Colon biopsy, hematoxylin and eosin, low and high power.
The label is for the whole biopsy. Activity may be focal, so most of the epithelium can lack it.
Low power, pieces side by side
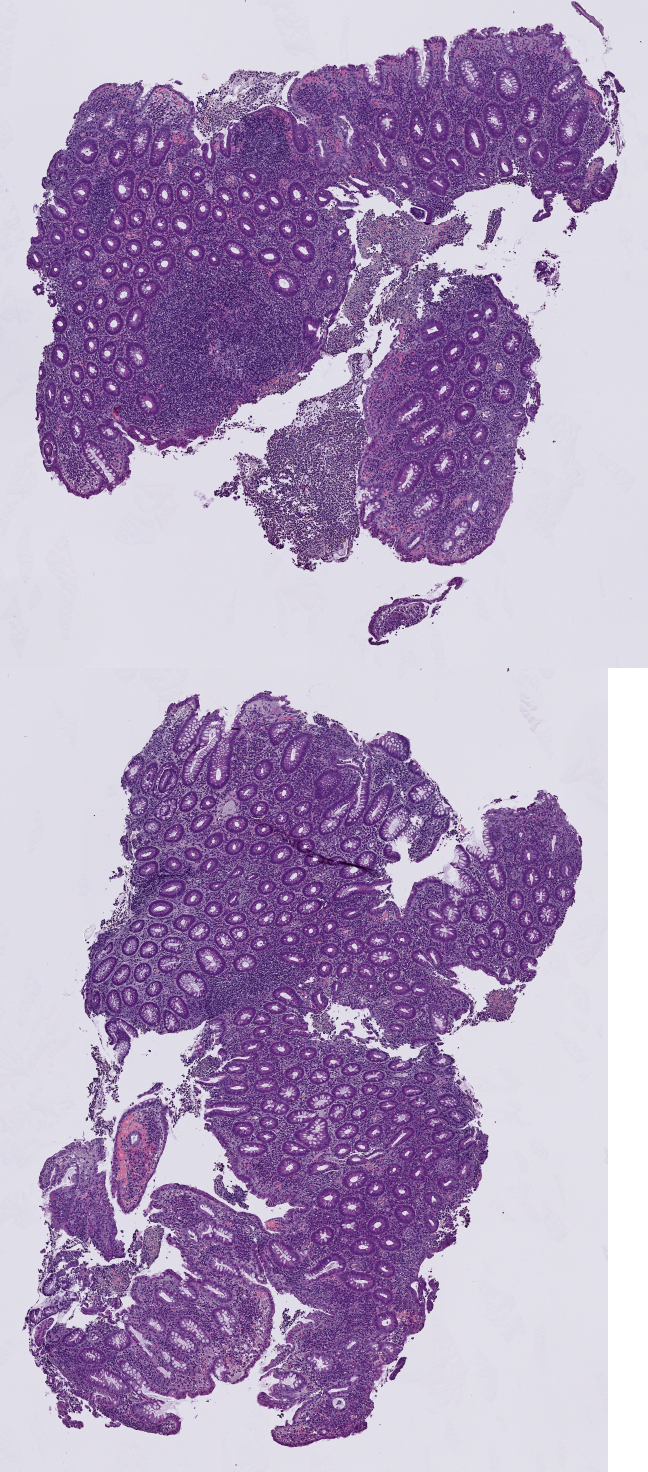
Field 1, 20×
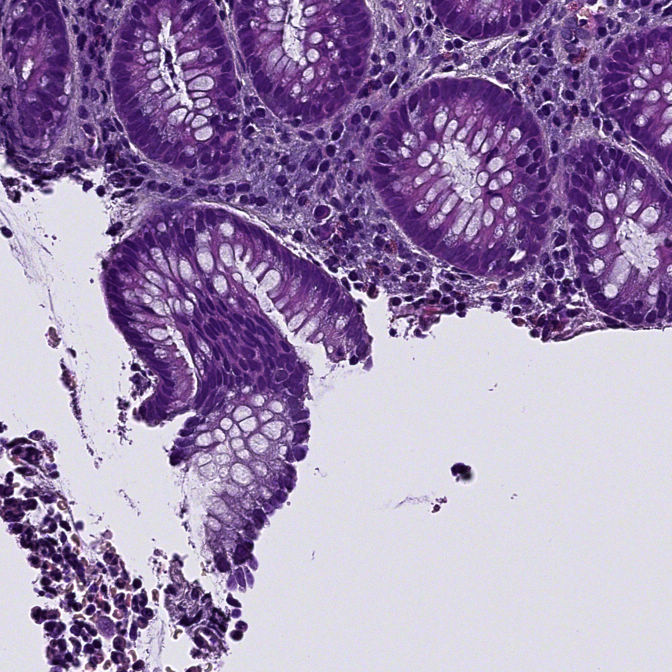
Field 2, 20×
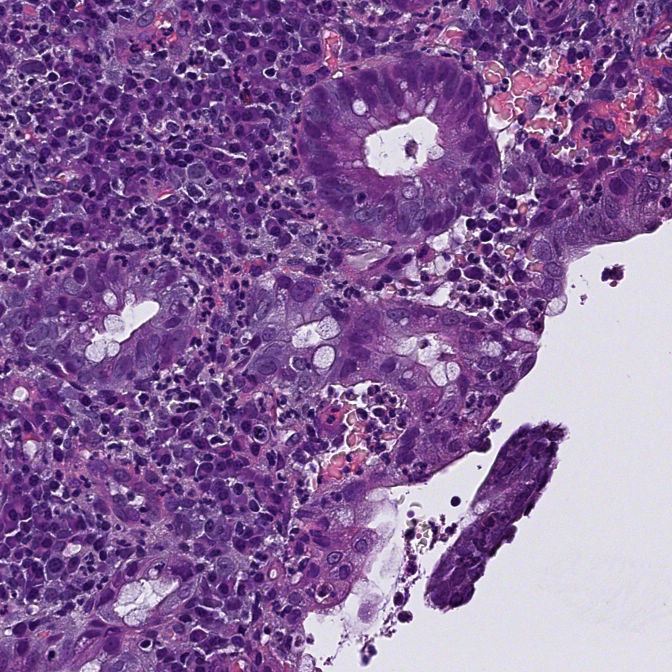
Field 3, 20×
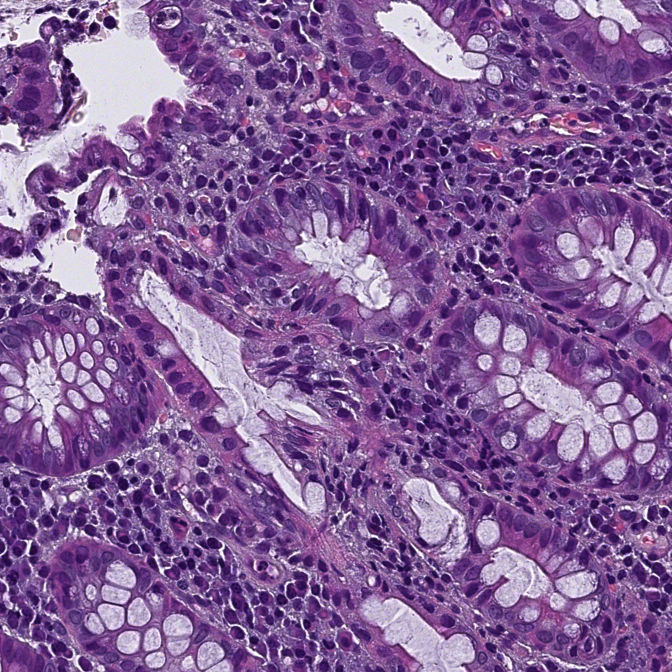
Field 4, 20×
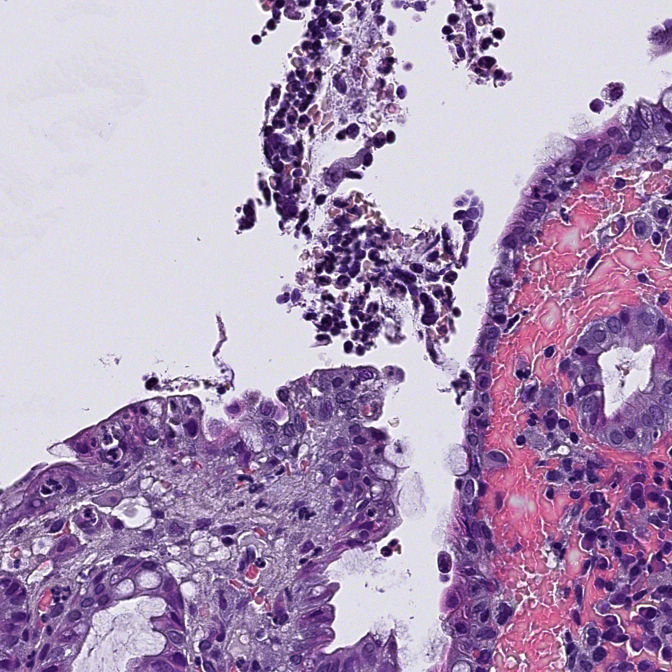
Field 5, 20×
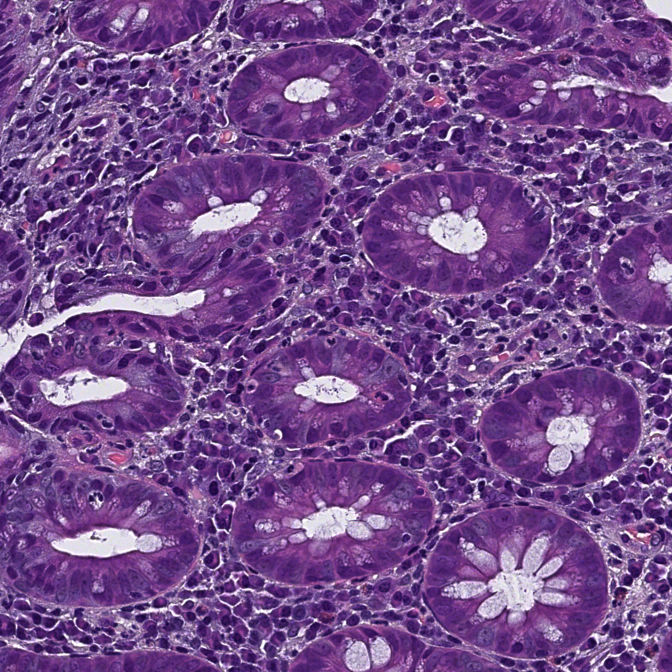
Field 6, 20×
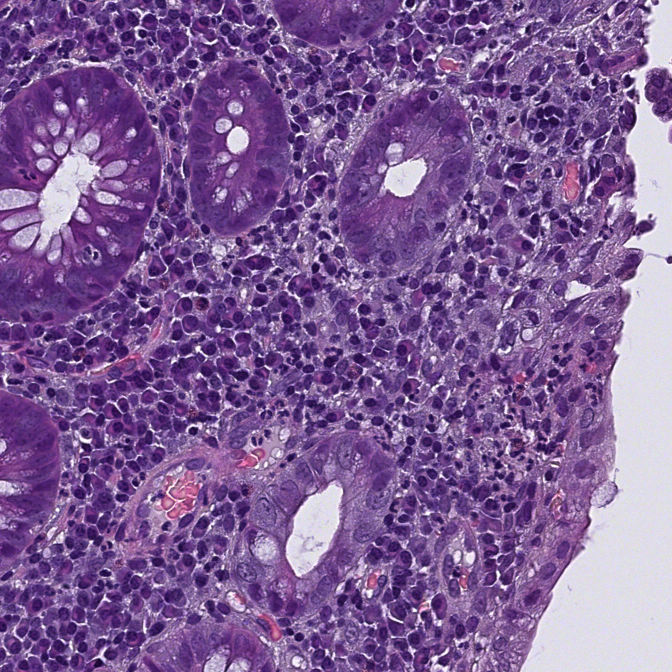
Colonic mucosa with active inflammation (intraepithelial neutrophils), in inflammatory bowel disease.